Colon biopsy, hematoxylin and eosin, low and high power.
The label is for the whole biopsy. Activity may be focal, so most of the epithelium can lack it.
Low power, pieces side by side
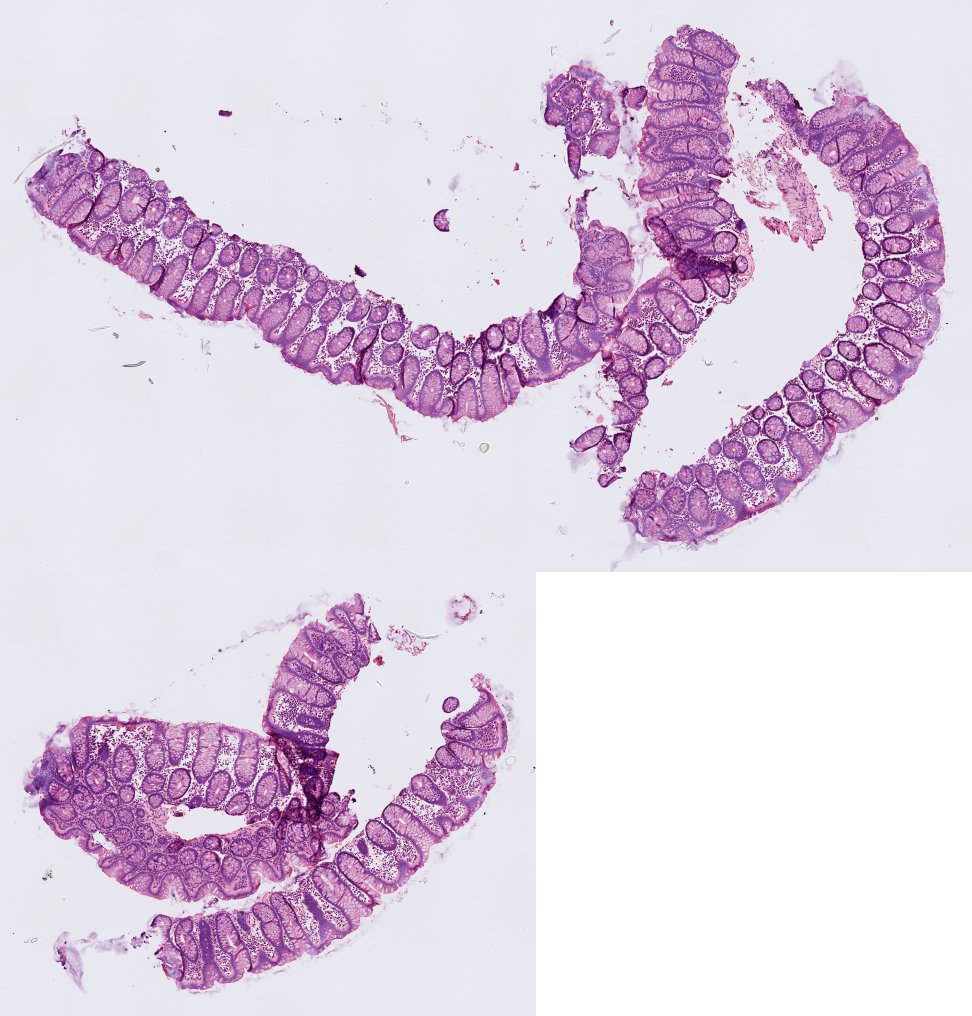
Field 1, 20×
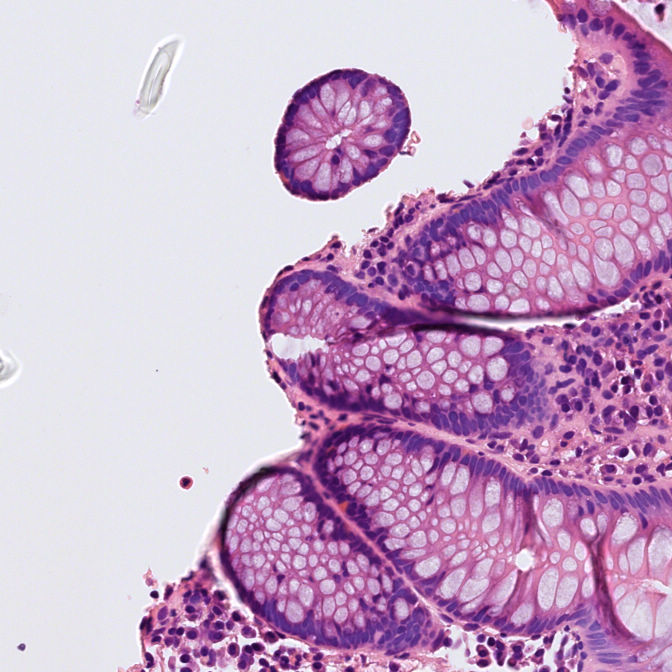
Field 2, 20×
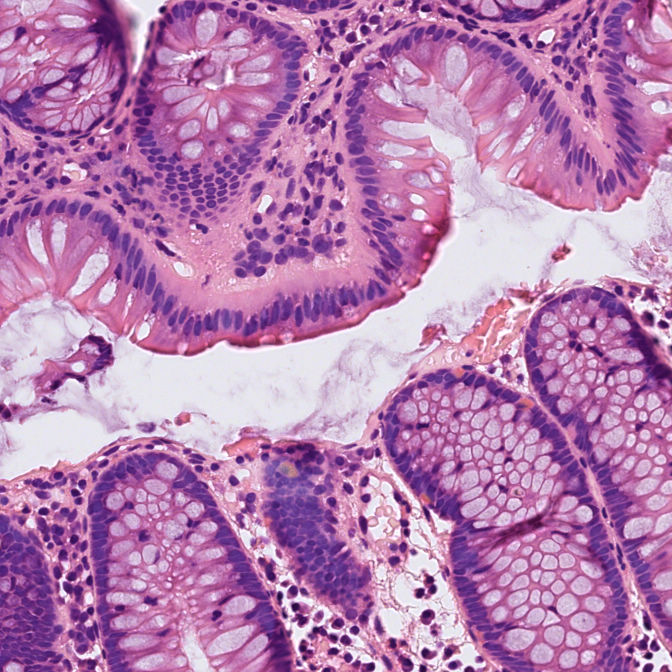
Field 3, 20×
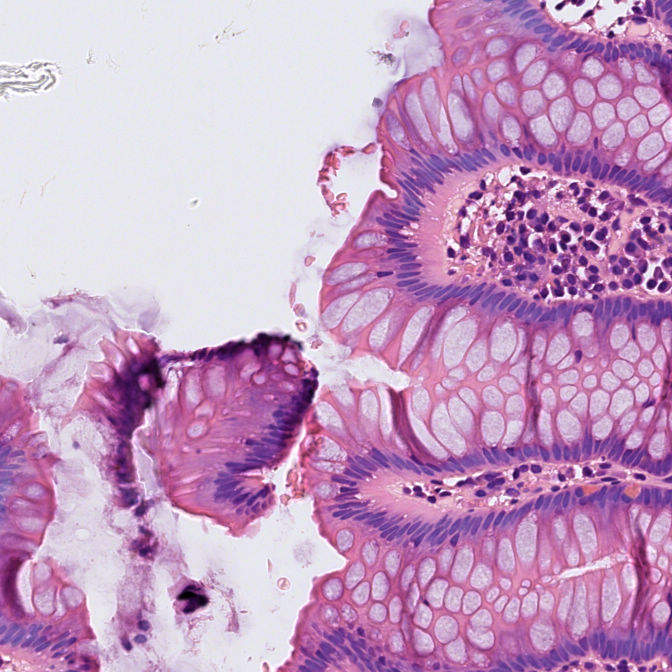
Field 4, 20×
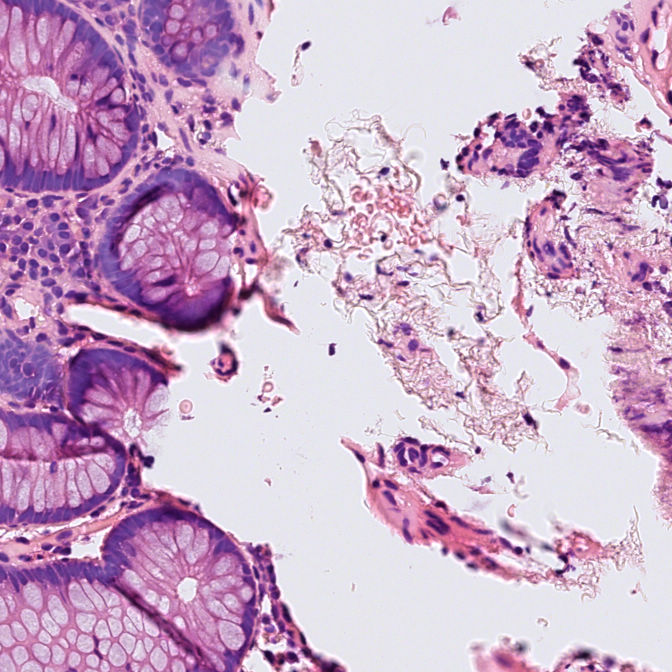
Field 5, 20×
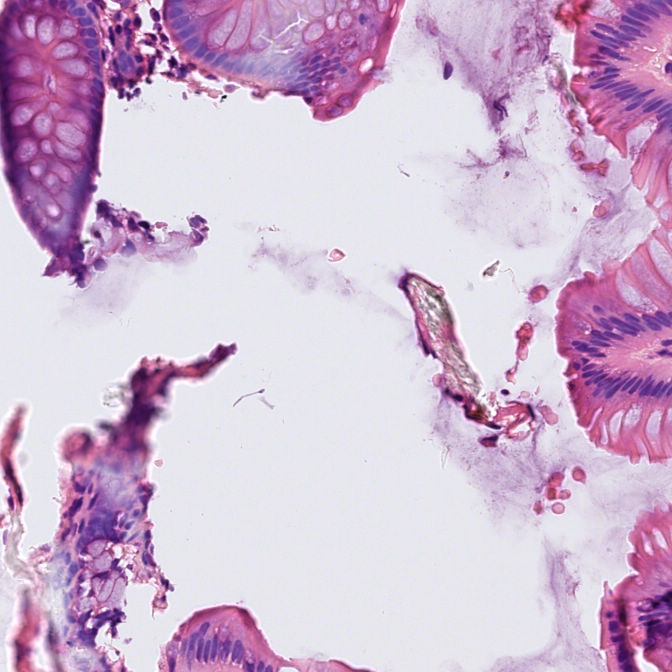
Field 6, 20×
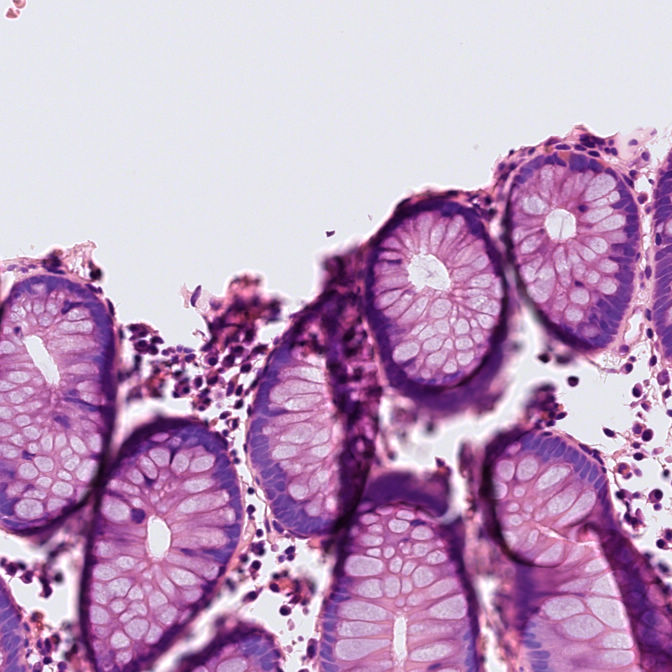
Colonic mucosa without active inflammation.